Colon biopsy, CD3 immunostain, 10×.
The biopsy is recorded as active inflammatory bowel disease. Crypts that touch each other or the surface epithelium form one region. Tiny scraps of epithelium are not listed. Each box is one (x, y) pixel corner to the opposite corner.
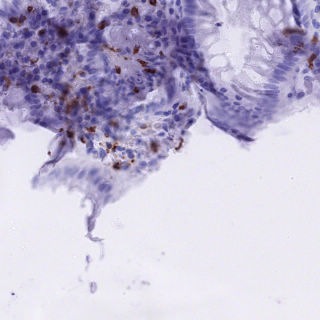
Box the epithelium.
(0, 86) to (55, 146)
(0, 0) to (24, 62)
(177, 0) to (314, 147)
(38, 161) to (119, 223)
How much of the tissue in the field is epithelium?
About 35%.